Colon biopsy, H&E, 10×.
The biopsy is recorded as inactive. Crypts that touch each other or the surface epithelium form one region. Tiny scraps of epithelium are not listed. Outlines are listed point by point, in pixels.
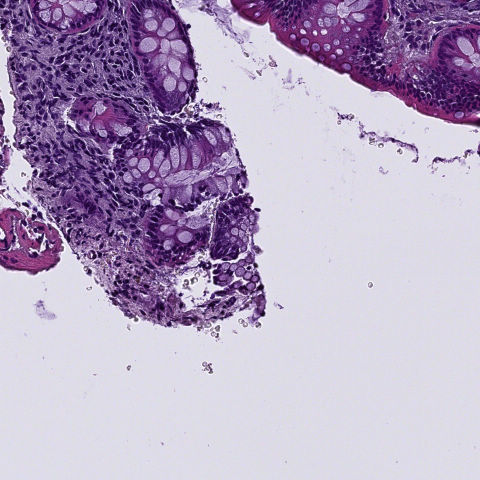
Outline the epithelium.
31,0 37,24 46,31 61,34 83,31 100,19 107,6 107,0
74,104 69,117 77,135 114,149 118,179 148,209 144,249 156,264 177,266 203,251 232,262 247,250 254,215 247,200 221,204 212,224 193,213 225,192 228,179 216,173 197,181 184,176 209,169 230,149 226,126 203,119 149,135 138,115 111,97 84,97
134,0 127,18 144,81 160,109 180,109 199,81 188,27 164,0
230,0 290,49 373,92 459,125 479,113 478,26 452,28 429,57 410,62 403,46 386,40 387,0
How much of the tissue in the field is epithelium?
About 40%.